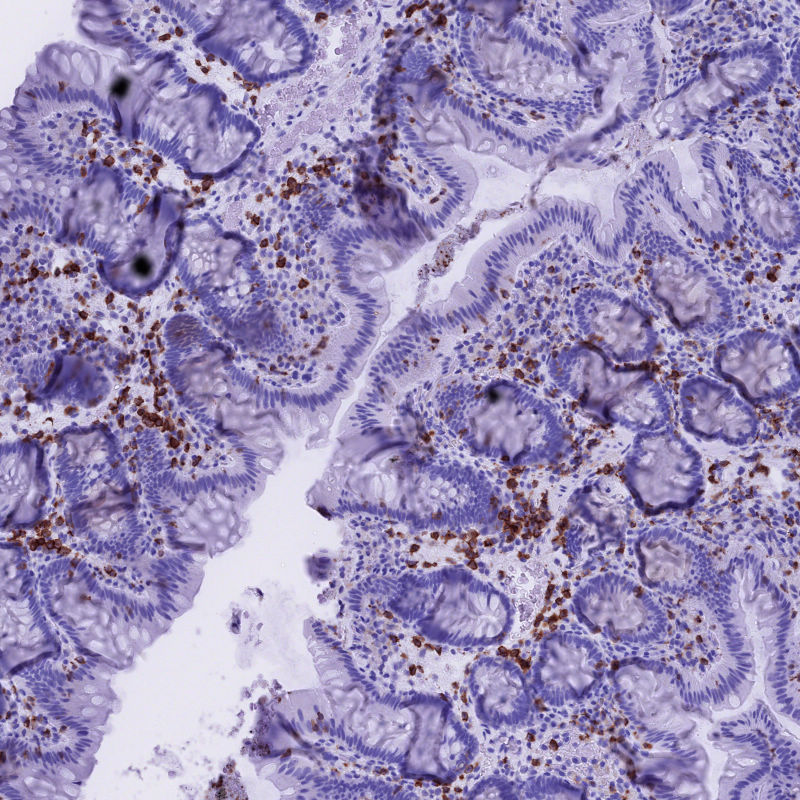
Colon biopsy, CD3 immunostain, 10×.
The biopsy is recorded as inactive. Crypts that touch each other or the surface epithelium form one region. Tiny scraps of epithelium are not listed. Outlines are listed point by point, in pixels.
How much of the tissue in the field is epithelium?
About 60%.
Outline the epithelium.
(779, 47) (759, 39) (718, 49) (669, 93) (656, 27) (698, 0) (572, 0) (558, 40) (523, 21) (524, 0) (461, 0) (458, 47) (469, 74) (488, 94) (540, 117) (527, 128) (461, 96) (428, 50) (401, 53) (387, 70) (385, 108) (440, 190) (426, 203) (380, 181) (345, 198) (324, 188) (303, 194) (301, 215) (320, 239) (348, 314) (323, 355) (319, 382) (265, 384) (192, 313) (175, 314) (164, 327) (169, 385) (192, 420) (227, 443) (232, 464) (182, 473) (156, 430) (135, 431) (137, 477) (169, 549) (144, 566) (147, 593) (104, 585) (76, 556) (52, 561) (36, 577) (26, 547) (0, 539) (0, 669) (21, 680) (64, 735) (55, 748) (14, 736) (0, 680) (0, 795) (80, 799) (115, 712) (115, 677) (194, 607) (207, 560) (242, 541) (244, 514) (280, 469) (286, 442) (326, 441) (361, 376) (327, 469) (306, 496) (309, 507) (329, 521) (367, 515) (412, 531) (498, 519) (501, 495) (486, 475) (422, 455) (390, 415) (451, 341) (495, 316) (518, 268) (560, 234) (605, 264) (621, 263) (637, 242) (650, 294) (671, 325) (704, 338) (724, 333) (735, 295) (670, 219) (707, 246) (725, 246) (736, 235) (735, 189) (753, 236) (778, 253) (799, 249) (797, 196) (753, 151) (730, 144) (718, 122) (775, 85) (785, 65); excluding (616, 174) (609, 187) (612, 201) (606, 209) (593, 202) (563, 195) (532, 198) (521, 216) (495, 234) (472, 256) (464, 278) (452, 287) (447, 297) (413, 307) (390, 330) (384, 329) (392, 313) (385, 276) (400, 269) (420, 250) (436, 242) (471, 213) (481, 172) (467, 156) (469, 153) (493, 158) (511, 168) (533, 174) (538, 171) (543, 175) (552, 174) (557, 170) (573, 170) (583, 175) (606, 171)
(80, 0) (84, 42) (47, 43) (0, 111) (0, 240) (18, 226) (39, 227) (57, 245) (92, 254) (103, 283) (131, 300) (173, 277) (243, 351) (289, 351) (293, 334) (270, 301) (250, 239) (117, 167) (76, 165) (49, 150) (41, 122) (91, 107) (119, 138) (192, 181) (218, 183) (248, 164) (263, 137) (219, 87) (137, 35) (124, 0)
(152, 0) (210, 61) (256, 88) (301, 78) (314, 63) (316, 45) (286, 0)
(306, 10) (318, 18) (326, 18) (344, 14) (358, 0) (297, 0)
(19, 384) (21, 391) (37, 404) (54, 402) (76, 407) (96, 407) (111, 390) (110, 381) (101, 370) (60, 354) (32, 361)
(437, 384) (441, 416) (475, 454) (510, 467) (553, 464) (562, 456) (567, 433) (557, 414) (524, 387) (507, 380) (482, 385) (464, 378)
(582, 289) (573, 309) (586, 340) (555, 353) (549, 374) (580, 407) (638, 432) (622, 466) (637, 505) (652, 515) (688, 513) (705, 489) (704, 464) (675, 427) (651, 368) (660, 341) (650, 313) (611, 290)
(799, 323) (794, 344) (764, 329) (748, 330) (721, 344) (713, 369) (740, 396) (703, 376) (690, 379) (680, 392) (681, 421) (686, 430) (706, 441) (730, 446) (750, 443) (759, 430) (755, 409) (782, 401) (799, 390)
(36, 439) (0, 442) (0, 530) (26, 530) (46, 515) (52, 483) (46, 448)
(63, 428) (54, 437) (54, 471) (69, 528) (93, 555) (113, 565) (137, 565) (145, 554) (147, 528) (119, 437) (102, 422)
(608, 478) (595, 477) (588, 481) (571, 509) (569, 527) (562, 536) (563, 553) (570, 570) (591, 563) (595, 553) (616, 540) (629, 523) (631, 509) (628, 496)
(243, 749) (257, 775) (277, 790) (278, 799) (425, 799) (381, 779) (347, 780) (325, 773) (304, 758) (303, 744) (331, 738) (367, 759) (395, 767) (407, 780) (443, 786) (471, 769) (480, 754) (480, 741) (448, 698) (429, 692) (397, 694) (371, 681) (335, 626) (312, 614) (302, 624) (302, 635) (319, 685) (260, 697) (252, 736)
(515, 624) (508, 596) (462, 568) (371, 573) (345, 596) (346, 611) (356, 622) (366, 616) (370, 601) (384, 603) (429, 639) (458, 648) (499, 645)
(467, 670) (476, 713) (495, 728) (581, 702) (608, 674) (617, 707) (654, 750) (639, 783) (655, 799) (799, 799) (799, 736) (788, 727) (799, 728) (797, 615) (754, 546) (718, 552) (669, 526) (633, 545) (644, 585) (704, 612) (721, 654) (709, 672) (640, 656) (608, 671) (594, 642) (567, 632) (546, 636) (531, 679) (493, 656); excluding (704, 723) (708, 724) (711, 727) (706, 735) (708, 740) (713, 743) (712, 745) (715, 749) (722, 751) (728, 758) (725, 762) (718, 764) (714, 768) (716, 772) (718, 771) (721, 772) (717, 776) (715, 781) (717, 784) (716, 788) (717, 793) (714, 799) (712, 798) (712, 793) (708, 787) (708, 784) (710, 782) (709, 772) (712, 760) (701, 743) (700, 738) (695, 736) (695, 734)
(575, 593) (575, 616) (592, 631) (616, 642) (648, 645) (658, 642) (667, 632) (670, 615) (640, 586) (619, 573) (603, 573)
(465, 798) (523, 799) (515, 786) (509, 780) (499, 775) (490, 775) (478, 781) (469, 789)
(525, 788) (525, 799) (591, 799) (581, 787) (554, 775) (538, 776)